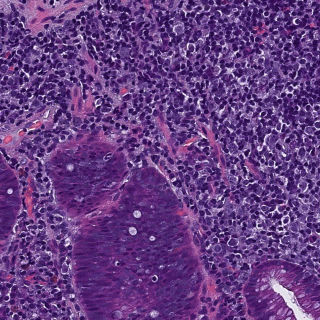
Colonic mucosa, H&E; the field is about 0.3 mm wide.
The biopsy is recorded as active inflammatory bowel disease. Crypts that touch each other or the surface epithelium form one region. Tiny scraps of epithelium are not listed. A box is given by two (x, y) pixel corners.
Epithelium:
(0, 153)-(22, 254)
(48, 136)-(204, 319)
(244, 259)-(319, 319)
Epithelium makes up about 25% of the tissue, in 3 regions, 3 cut by the border.